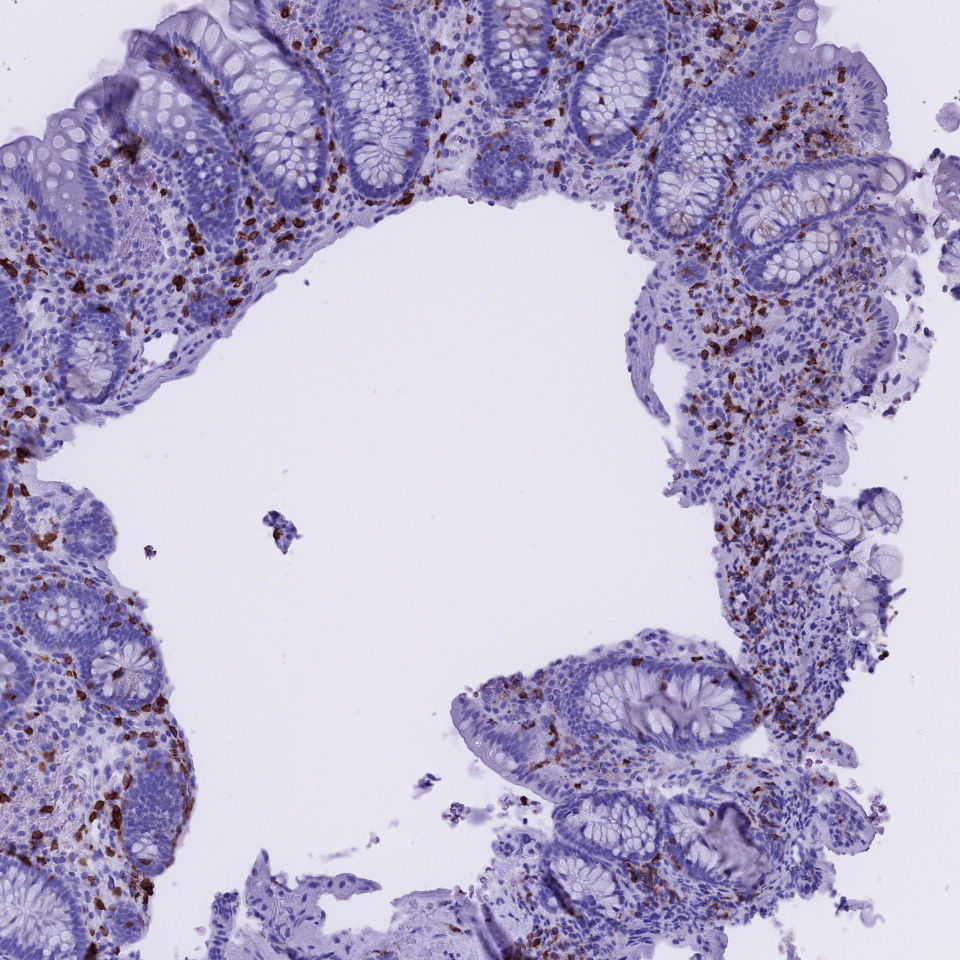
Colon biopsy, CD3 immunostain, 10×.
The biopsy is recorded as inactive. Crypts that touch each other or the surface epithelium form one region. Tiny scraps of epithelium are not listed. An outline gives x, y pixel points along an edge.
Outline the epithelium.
(271, 0) (226, 0) (221, 19) (194, 5) (152, 29) (137, 29) (118, 73) (53, 113) (41, 136) (0, 146) (0, 195) (21, 201) (73, 259) (105, 263) (119, 242) (94, 164) (106, 131) (114, 141) (173, 164) (201, 233) (215, 243) (231, 239) (239, 166) (211, 104) (173, 77) (185, 60) (197, 63) (228, 99) (244, 157) (262, 188) (287, 212) (308, 207) (331, 161) (325, 96) (273, 26)
(319, 0) (319, 58) (350, 183) (372, 201) (396, 197) (431, 148) (431, 61) (402, 0)
(524, 129) (505, 129) (480, 144) (468, 170) (470, 189) (479, 199) (514, 203) (529, 191) (536, 150)
(477, 0) (487, 82) (504, 110) (523, 110) (551, 70) (558, 0)
(661, 0) (626, 0) (618, 25) (595, 46) (571, 90) (573, 127) (596, 157) (621, 150) (657, 104) (667, 58)
(766, 0) (772, 16) (765, 36) (732, 72) (697, 89) (666, 131) (649, 181) (650, 226) (669, 243) (694, 242) (718, 219) (764, 117) (788, 97) (841, 86) (852, 102) (844, 133) (862, 155) (797, 161) (750, 188) (727, 226) (733, 246) (751, 253) (741, 273) (760, 295) (798, 291) (839, 261) (850, 231) (867, 223) (886, 249) (890, 285) (919, 296) (923, 275) (911, 255) (930, 249) (927, 219) (903, 197) (916, 172) (890, 151) (886, 82) (862, 51) (819, 40) (816, 0)
(950, 154) (938, 166) (932, 180) (934, 205) (939, 211) (932, 225) (932, 233) (937, 238) (947, 235) (938, 268) (946, 276) (951, 290) (959, 296) (959, 228) (946, 234) (950, 223) (959, 219) (959, 155)
(0, 268) (0, 359) (14, 353) (22, 344) (26, 335) (26, 325) (11, 287)
(98, 302) (87, 303) (71, 316) (57, 352) (57, 374) (64, 397) (90, 406) (102, 404) (115, 392) (132, 356) (131, 329) (119, 310)
(185, 306) (189, 317) (201, 326) (217, 325) (231, 316) (235, 310) (232, 297) (220, 289) (200, 289) (189, 298)
(877, 291) (858, 298) (860, 315) (867, 328) (867, 339) (850, 357) (843, 378) (846, 400) (851, 405) (873, 395) (880, 378) (894, 363) (898, 352) (899, 312) (884, 293)
(89, 498) (66, 522) (64, 546) (75, 557) (104, 567) (117, 550) (117, 529) (106, 507)
(272, 510) (264, 518) (264, 521) (273, 528) (273, 537) (276, 543) (286, 552) (287, 544) (297, 535) (296, 529) (278, 512)
(884, 487) (865, 490) (845, 504) (832, 504) (818, 517) (822, 530) (845, 553) (833, 568) (833, 585) (845, 601) (850, 631) (873, 642) (888, 625) (895, 597) (892, 584) (901, 575) (902, 554) (879, 544) (868, 554) (860, 550) (868, 533) (879, 530) (887, 535) (903, 523) (900, 498)
(0, 639) (0, 718) (9, 710) (17, 710) (28, 702) (36, 687) (36, 676) (27, 658) (14, 645)
(20, 591) (19, 620) (35, 643) (47, 652) (71, 652) (78, 660) (82, 683) (104, 705) (142, 709) (164, 688) (165, 662) (158, 643) (133, 623) (113, 595) (63, 581)
(157, 749) (144, 759) (120, 804) (119, 841) (131, 866) (145, 877) (161, 875) (172, 865) (182, 810) (177, 768)
(452, 703) (453, 724) (471, 752) (552, 807) (557, 836) (543, 845) (539, 900) (547, 914) (572, 917) (585, 929) (592, 917) (616, 925) (627, 915) (620, 881) (592, 854) (647, 861) (663, 847) (674, 868) (695, 881) (737, 893) (763, 886) (769, 851) (754, 842) (751, 822) (734, 802) (685, 793) (650, 804) (625, 790) (586, 792) (542, 758) (540, 735) (530, 725) (500, 725) (464, 694)
(543, 689) (543, 702) (571, 746) (616, 737) (651, 755) (741, 743) (757, 726) (761, 701) (752, 683) (734, 673) (634, 655) (564, 669)
(0, 850) (0, 954) (89, 959) (84, 908) (65, 882) (38, 863)
(120, 900) (112, 907) (109, 917) (114, 939) (121, 948) (126, 948) (137, 943) (144, 935) (146, 924) (140, 911) (131, 902)
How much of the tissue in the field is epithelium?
About 40%.